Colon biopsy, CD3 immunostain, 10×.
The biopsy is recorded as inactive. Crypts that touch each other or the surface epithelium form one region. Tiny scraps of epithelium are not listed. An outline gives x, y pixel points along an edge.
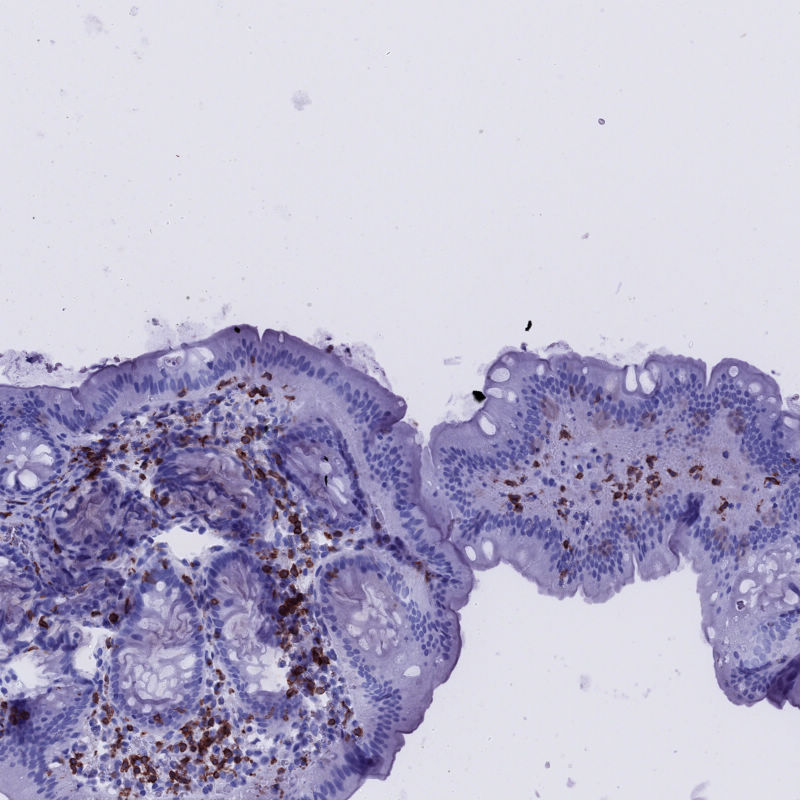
Epithelium makes up about 65% of the tissue, in 6 regions, 2 cut by the border.
Epithelium:
0,385 0,490 31,497 64,465 58,430 88,432 227,378 269,382 302,405 272,457 335,536 369,516 348,428 416,554 347,554 323,568 321,612 348,665 358,727 305,781 236,799 349,799 379,777 457,662 460,613 479,574 500,564 549,597 588,603 688,565 726,696 799,709 799,654 774,659 799,621 799,412 747,362 709,368 653,353 618,365 510,350 486,371 483,405 427,441 400,398 349,360 248,325 110,365 77,387; excluding 491,497 532,465 561,424 578,443 612,442 663,468 731,461 775,485 731,522 719,521 694,487 669,489 643,505 607,506 585,528 568,526 545,507 507,510
112,475 92,475 60,501 53,514 53,526 63,542 89,548 111,532 121,498 120,483
161,455 152,496 163,513 196,516 230,541 251,543 265,536 274,507 248,467 224,450 195,444
0,545 0,641 12,661 33,662 44,681 17,690 8,700 0,739 0,793 9,799 115,799 81,787 65,762 80,736 94,687 90,675 77,666 87,633 66,623 31,638 26,635 35,610 35,569 23,554
168,550 155,554 133,581 131,608 110,653 113,700 152,732 164,732 193,712 205,678 200,614
222,553 205,578 220,659 244,708 262,725 284,725 308,706 306,695 292,687 264,685 280,629 273,572 241,550